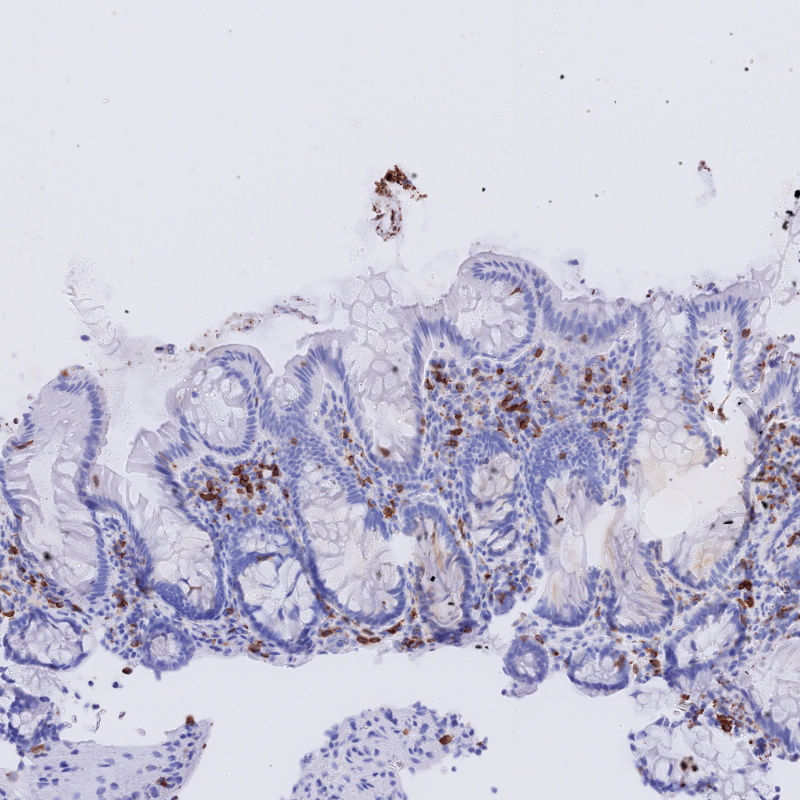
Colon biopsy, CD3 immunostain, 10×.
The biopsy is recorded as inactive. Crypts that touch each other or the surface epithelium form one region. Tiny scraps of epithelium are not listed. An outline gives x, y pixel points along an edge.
Epithelium makes up about 60% of the tissue, in 8 regions, 3 cut by the border.
Epithelium:
(775, 279) (752, 267) (746, 279) (687, 297) (660, 288) (642, 301) (568, 298) (525, 258) (483, 250) (472, 253) (447, 292) (427, 304) (405, 301) (388, 271) (372, 268) (356, 298) (341, 306) (349, 326) (314, 332) (306, 353) (289, 360) (269, 384) (274, 370) (249, 344) (217, 346) (167, 394) (168, 419) (155, 430) (142, 428) (127, 456) (126, 472) (145, 473) (160, 491) (149, 518) (149, 500) (141, 493) (133, 504) (131, 482) (98, 462) (112, 421) (105, 387) (80, 364) (62, 369) (22, 413) (0, 453) (0, 517) (6, 506) (19, 553) (38, 570) (45, 590) (61, 599) (58, 611) (33, 606) (5, 628) (0, 616) (3, 658) (30, 671) (23, 682) (37, 689) (9, 684) (10, 739) (39, 751) (57, 738) (53, 702) (40, 690) (91, 653) (84, 645) (87, 631) (62, 609) (94, 614) (107, 597) (112, 566) (104, 515) (123, 523) (147, 593) (188, 621) (206, 623) (222, 613) (230, 587) (251, 629) (289, 655) (309, 649) (331, 607) (372, 629) (403, 616) (407, 575) (389, 547) (402, 533) (415, 539) (422, 623) (438, 645) (460, 646) (477, 624) (477, 586) (443, 508) (424, 500) (390, 520) (316, 429) (313, 408) (325, 384) (334, 384) (369, 462) (387, 478) (409, 482) (424, 463) (429, 355) (450, 348) (466, 360) (507, 363) (534, 342) (540, 324) (559, 341) (590, 351) (635, 334) (619, 491) (609, 505) (616, 511) (627, 509) (624, 490) (638, 505) (644, 490) (653, 496) (651, 474) (665, 463) (686, 474) (722, 456) (706, 423) (709, 388) (698, 382) (696, 370) (714, 329) (729, 326) (734, 334) (729, 387) (746, 395) (737, 407) (752, 458) (743, 464) (737, 506) (721, 506) (700, 534) (678, 536) (668, 556) (662, 540) (643, 541) (613, 522) (604, 541) (612, 569) (583, 561) (579, 570) (569, 570) (559, 553) (567, 534) (582, 533) (606, 501) (601, 454) (592, 431) (577, 421) (549, 427) (531, 451) (529, 503) (536, 550) (549, 577) (535, 615) (560, 627) (579, 626) (603, 587) (612, 629) (642, 638) (660, 633) (675, 614) (660, 571) (699, 591) (721, 583) (757, 521) (753, 488) (768, 457) (773, 410) (784, 402) (799, 419) (799, 352) (789, 349) (789, 339) (767, 332) (761, 310); excluding (54, 443) (58, 443) (59, 448) (58, 455) (50, 472) (50, 481) (54, 488) (52, 500) (57, 509) (54, 520) (60, 535) (60, 544) (58, 546) (44, 541) (38, 543) (34, 542) (38, 527) (45, 521) (45, 515) (41, 505) (41, 493) (30, 473) (25, 471) (32, 461) (43, 455); excluding (267, 436) (277, 446) (277, 460) (299, 535) (280, 519) (251, 513) (232, 526) (224, 547) (190, 507) (178, 474) (204, 451) (229, 460) (246, 457) (261, 437); excluding (362, 328) (365, 331) (365, 335) (364, 336) (365, 339) (358, 345) (358, 347) (365, 347) (370, 351) (371, 354) (365, 357) (365, 358) (369, 361) (367, 366) (365, 368) (359, 365) (357, 368) (353, 370) (352, 367) (356, 363) (356, 359) (355, 358) (349, 361) (345, 359) (345, 356) (347, 350) (349, 348) (352, 342) (355, 342) (356, 343) (358, 341) (358, 338) (356, 336) (356, 334) (358, 332) (358, 329) (359, 328); excluding (486, 306) (490, 312) (490, 316) (486, 319) (483, 315) (481, 326) (479, 328) (473, 326) (468, 334) (465, 333) (464, 330) (458, 328) (456, 323) (458, 321) (458, 315) (460, 313) (476, 312) (479, 304) (481, 305) (480, 309)
(480, 427) (467, 437) (463, 446) (460, 474) (465, 497) (474, 513) (472, 528) (478, 548) (491, 559) (503, 559) (514, 553) (522, 541) (519, 501) (524, 481) (520, 453) (505, 432)
(154, 623) (147, 629) (142, 642) (144, 662) (157, 672) (178, 671) (195, 655) (193, 643) (186, 632) (165, 621)
(522, 636) (516, 638) (507, 650) (503, 660) (504, 668) (515, 681) (527, 687) (534, 687) (546, 678) (549, 660) (541, 645)
(732, 602) (720, 599) (701, 607) (666, 643) (663, 678) (671, 690) (691, 693) (742, 649) (747, 619)
(784, 625) (774, 631) (756, 663) (760, 674) (776, 670) (771, 693) (765, 694) (748, 678) (743, 695) (756, 723) (799, 758) (799, 628)
(625, 653) (609, 644) (590, 646) (570, 660) (567, 675) (584, 691) (613, 694) (624, 689) (630, 681) (631, 667)
(627, 734) (636, 769) (644, 782) (659, 793) (727, 799) (726, 789) (737, 784) (736, 776) (743, 782) (750, 781) (762, 769) (759, 754) (744, 740) (735, 743) (732, 755) (726, 758) (730, 762) (725, 769) (719, 761) (723, 753) (713, 740) (712, 730) (730, 740) (741, 736) (705, 717) (672, 720) (658, 717)